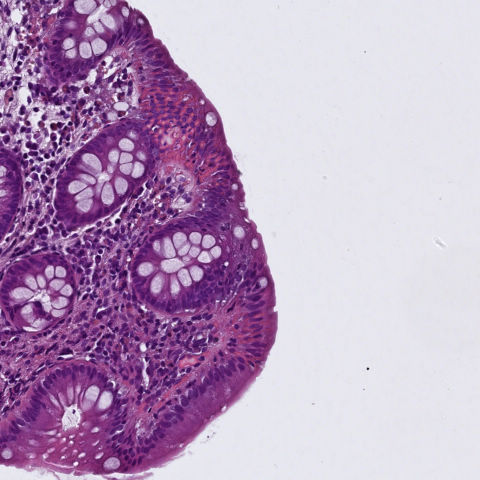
Colonic mucosa, H&E; the field is about 0.4 mm wide.
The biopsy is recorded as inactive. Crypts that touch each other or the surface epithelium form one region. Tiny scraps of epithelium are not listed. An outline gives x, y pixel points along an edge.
Epithelium:
64,0 45,43 48,72 70,83 107,58 126,58 147,119 105,128 70,159 57,184 56,214 83,227 117,211 160,169 184,171 192,203 142,244 130,264 132,289 164,315 219,307 238,324 154,424 110,372 85,360 60,363 0,422 0,465 134,474 183,451 260,373 278,331 276,289 215,107 128,2
58,253 28,256 4,276 1,307 12,332 35,340 63,325 74,310 79,293 77,274
0,147 0,244 11,228 24,199 24,178 19,159
Epithelium makes up about 60% of the tissue, in 3 regions, 3 cut by the border.